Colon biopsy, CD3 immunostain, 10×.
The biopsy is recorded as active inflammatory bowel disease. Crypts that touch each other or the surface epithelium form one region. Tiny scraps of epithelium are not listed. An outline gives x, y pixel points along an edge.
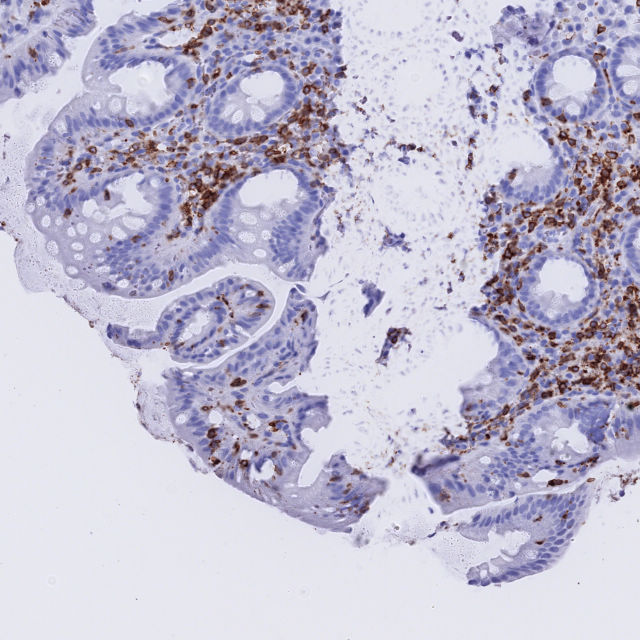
Epithelium makes up about 50% of the tissue, in 11 regions, 5 cut by the border.
Epithelium:
(94, 0) (63, 0) (47, 11) (52, 18) (48, 26) (13, 54) (0, 58) (0, 106) (10, 99) (21, 99) (46, 78) (58, 74) (72, 56) (69, 45) (98, 24)
(105, 28) (83, 61) (83, 91) (48, 124) (27, 155) (22, 175) (23, 211) (67, 278) (100, 295) (125, 300) (160, 297) (229, 263) (261, 265) (296, 286) (310, 282) (319, 257) (310, 239) (322, 203) (321, 187) (284, 159) (269, 160) (239, 180) (211, 214) (204, 234) (180, 247) (164, 242) (176, 211) (176, 189) (162, 173) (145, 170) (136, 184) (150, 208) (130, 209) (112, 219) (110, 211) (126, 204) (124, 179) (133, 176) (135, 168) (124, 167) (88, 185) (66, 188) (61, 183) (63, 158) (80, 142) (160, 125) (186, 105) (197, 86) (189, 62) (175, 53) (142, 47) (146, 37) (174, 24) (195, 0) (175, 0) (148, 14) (131, 11); excluding (296, 179) (293, 201) (284, 198) (272, 207) (263, 203) (248, 205) (242, 202) (240, 191) (247, 182) (259, 175) (268, 176) (273, 171) (279, 171) (282, 174) (290, 173); excluding (159, 64) (164, 69) (163, 81) (167, 97) (161, 104) (147, 98) (143, 102) (142, 109) (129, 112) (129, 98) (117, 83) (110, 82) (110, 76) (123, 68) (138, 69) (143, 63) (148, 67)
(294, 76) (280, 64) (256, 63) (217, 95) (206, 116) (207, 126) (224, 139) (265, 131) (298, 102) (300, 89); excluding (279, 74) (283, 81) (283, 89) (279, 94) (267, 98) (255, 98) (250, 103) (247, 102) (248, 94) (241, 88) (241, 83) (244, 79) (248, 79) (253, 75) (262, 75) (266, 71)
(575, 47) (551, 53) (534, 76) (540, 109) (563, 125) (591, 120) (608, 100) (608, 83) (600, 64); excluding (559, 60) (566, 57) (577, 57) (582, 61) (586, 60) (589, 64) (588, 68) (594, 72) (595, 78) (592, 87) (586, 91) (583, 98) (571, 94) (562, 97) (555, 96) (554, 93) (558, 83) (554, 79) (555, 64)
(621, 39) (614, 47) (609, 73) (618, 96) (639, 111) (639, 34)
(548, 130) (541, 133) (541, 138) (550, 152) (549, 163) (532, 163) (527, 170) (524, 165) (516, 164) (499, 179) (497, 189) (501, 196) (514, 205) (540, 206) (552, 199) (564, 184) (570, 162)
(572, 248) (545, 251) (518, 283) (519, 302) (525, 313) (552, 329) (581, 321) (598, 296) (598, 281) (589, 260); excluding (548, 261) (563, 259) (579, 267) (587, 282) (579, 299) (571, 300) (566, 293) (559, 295) (552, 290) (543, 292) (538, 289) (541, 283) (540, 272)
(639, 219) (627, 229) (623, 242) (623, 254) (626, 264) (639, 279)
(106, 325) (105, 338) (116, 346) (165, 350) (174, 362) (190, 364) (162, 373) (163, 410) (177, 439) (226, 484) (335, 533) (358, 523) (387, 490) (383, 479) (367, 477) (341, 451) (311, 484) (298, 484) (314, 452) (302, 431) (317, 433) (333, 420) (328, 397) (296, 384) (280, 392) (270, 388) (275, 382) (284, 387) (309, 370) (318, 347) (317, 305) (300, 290) (290, 292) (273, 327) (247, 347) (249, 336) (272, 315) (275, 298) (263, 284) (240, 275) (179, 295) (153, 329) (118, 320); excluding (210, 395) (251, 381) (256, 398) (267, 412) (292, 419) (290, 438) (281, 447) (257, 454) (253, 447) (236, 439) (231, 429) (210, 421); excluding (294, 335) (300, 348) (299, 361) (282, 372) (275, 372) (269, 376) (264, 376) (262, 371) (269, 364) (270, 359) (284, 346) (287, 340)
(484, 317) (480, 317) (477, 324) (492, 338) (497, 350) (476, 379) (459, 388) (462, 397) (459, 413) (466, 419) (488, 415) (506, 406) (516, 394) (526, 366) (515, 344)
(639, 402) (617, 409) (605, 398) (551, 401) (522, 418) (500, 446) (415, 459) (410, 471) (442, 514) (476, 509) (455, 525) (465, 539) (526, 535) (514, 552) (504, 549) (470, 567) (469, 586) (511, 583) (562, 559) (595, 498) (589, 474) (606, 462) (639, 457); excluding (555, 433) (561, 428) (569, 428) (576, 423) (576, 429) (586, 438) (588, 445) (586, 447) (583, 446) (579, 452) (567, 445) (560, 449) (554, 442) (557, 440)